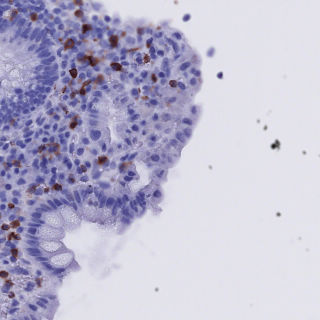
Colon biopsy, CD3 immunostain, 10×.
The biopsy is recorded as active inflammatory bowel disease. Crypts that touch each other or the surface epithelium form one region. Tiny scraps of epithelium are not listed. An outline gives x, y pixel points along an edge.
Epithelium makes up about 40% of the tissue, in 3 regions, 2 cut by the border.
Epithelium:
(0, 4) (0, 133) (38, 114) (57, 81) (58, 64) (47, 32)
(201, 102) (191, 104) (177, 131) (169, 139) (127, 159) (121, 168) (119, 185) (115, 190) (107, 191) (92, 186) (67, 189) (52, 195) (32, 211) (25, 230) (25, 249) (45, 271) (49, 284) (44, 291) (4, 319) (54, 318) (59, 307) (59, 290) (79, 268) (75, 253) (65, 242) (67, 235) (86, 224) (122, 235) (139, 218) (155, 209) (163, 198) (163, 185) (169, 170) (180, 158) (203, 115)
(108, 79) (92, 94) (86, 125) (94, 145) (107, 154) (115, 154) (140, 140) (143, 120) (138, 106) (123, 84)